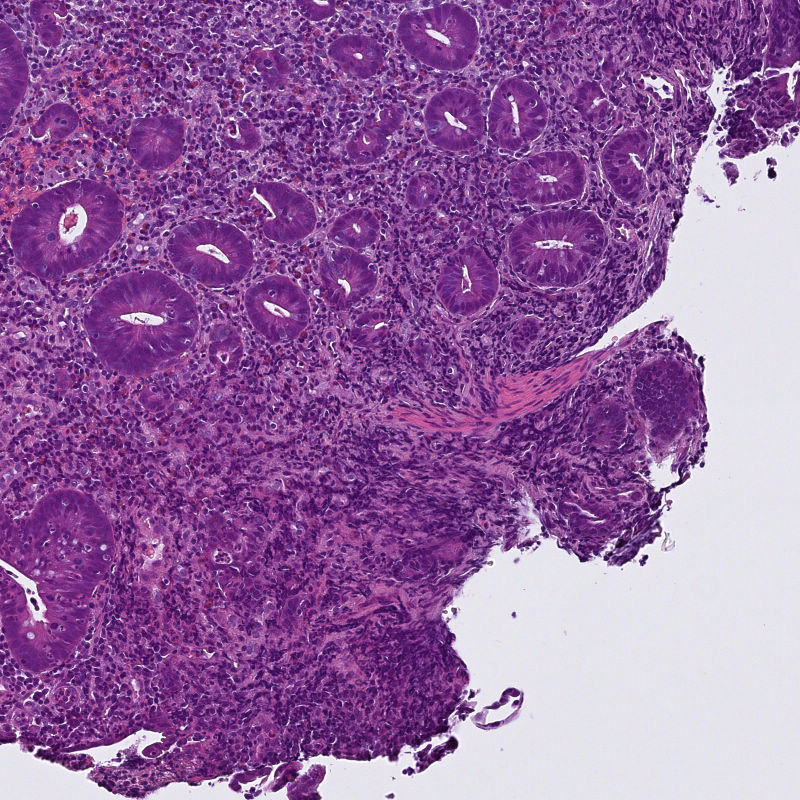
Colonic mucosa, H&E; the field is about 0.7 mm wide.
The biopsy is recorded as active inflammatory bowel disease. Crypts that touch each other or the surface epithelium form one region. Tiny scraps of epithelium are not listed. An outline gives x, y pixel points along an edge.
Epithelium:
0,22 1,136 10,128 18,106 27,91 29,68 20,43 14,34
32,1 26,8 26,15 32,24 34,35 49,45 57,43 62,35 59,21 67,15 67,6 61,0
65,103 53,105 36,124 36,128 41,134 49,136 55,141 67,138 77,129 80,119 75,110
171,115 148,116 130,134 128,149 140,166 148,171 157,172 171,167 183,153 186,129 182,122
223,123 221,133 228,143 235,149 243,152 250,152 256,150 261,145 262,137 248,118 231,117
250,51 249,61 267,86 277,89 290,80 292,66 287,56 271,48 255,48
296,0 302,13 311,19 326,18 333,12 337,4 337,0
330,48 330,54 337,64 361,79 375,75 385,58 381,46 363,35 340,38
399,107 386,106 377,116 369,117 347,145 347,152 354,162 364,165 385,152 390,138 404,118 403,111
405,14 398,36 414,58 449,71 466,66 473,58 479,33 473,18 459,6 446,3
548,111 530,84 509,79 494,94 488,123 475,96 448,89 430,102 425,124 433,143 446,150 462,152 475,146 487,127 498,143 514,150 538,136 545,127
587,81 577,89 574,106 580,115 587,120 603,119 609,113 607,99 596,82
772,0 766,53 767,91 781,110 791,114 799,108 799,74 792,98 788,91 789,75 784,70 799,63 799,0
108,186 76,180 29,201 11,230 19,261 39,278 52,281 101,258 118,240 124,224 123,204
175,231 168,243 172,261 179,271 204,284 234,284 253,263 250,242 232,225 200,219
244,197 261,210 263,230 272,239 292,243 314,229 316,211 297,191 281,183 251,184
367,209 350,210 334,223 330,238 340,248 320,265 323,296 341,310 370,295 377,283 370,262 361,253 376,241 380,230 377,218
431,174 421,173 410,182 407,187 407,199 411,205 424,208 437,201 441,193 441,183 438,178
474,246 461,249 449,258 438,281 438,293 444,305 457,315 468,316 485,308 494,299 499,285 496,270
594,214 562,209 531,216 509,240 514,268 533,283 547,287 579,282 601,258 607,241 606,230
580,159 566,151 550,151 528,157 509,177 514,196 539,205 564,202 579,196 586,179
641,128 618,135 602,155 604,174 616,193 634,204 645,195 645,167 654,145 652,138
157,272 113,281 94,298 84,320 100,357 129,376 147,374 188,350 200,325 193,299
219,325 210,335 209,358 217,372 225,375 237,368 244,348 234,329 227,325
281,276 268,277 255,284 245,297 251,321 260,333 276,343 294,339 304,330 310,316 305,295
387,313 369,311 363,314 350,331 352,343 359,348 369,348 384,342 394,324
538,320 525,318 512,328 510,335 511,344 517,352 525,351 540,335 542,325
671,359 646,364 637,372 631,386 633,400 650,425 653,441 661,448 682,432 698,403 694,378 684,366
75,490 50,494 20,525 0,506 0,557 36,583 45,606 36,619 23,587 0,567 3,630 14,656 32,671 70,656 86,633 91,595 117,553 109,516
568,486 559,498 558,509 573,532 586,541 600,541 608,536 615,526 610,512 598,504 581,485
606,402 592,412 586,423 585,433 593,445 601,447 605,452 614,452 623,442 627,418 619,405
472,540 468,536 459,536 436,544 411,548 394,563 392,577 395,581 405,584 427,579 459,566 469,555 473,547
180,735 171,722 156,718 136,723 122,730 112,732 87,742 74,744 68,747 58,747 55,751 61,755 70,755 92,748 110,746 144,730 159,733 161,735 159,741 146,746 142,750 142,755 145,759 153,760 174,747 180,740
326,767 321,764 313,764 303,775 300,774 301,764 299,762 286,763 276,769 264,767 236,774 229,786 238,792 243,784 272,775 273,781 269,785 272,792 285,788 288,799 320,799 321,795 318,787 325,778
Epithelium makes up about 20% of the tissue, in 34 regions, 6 cut by the border.